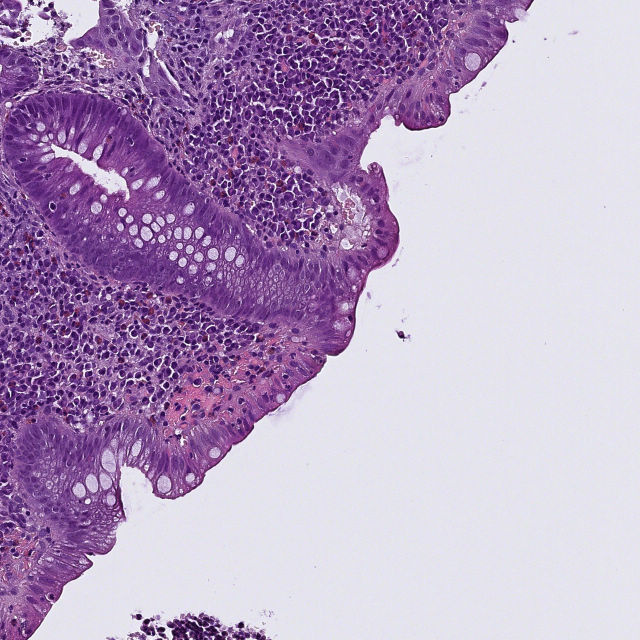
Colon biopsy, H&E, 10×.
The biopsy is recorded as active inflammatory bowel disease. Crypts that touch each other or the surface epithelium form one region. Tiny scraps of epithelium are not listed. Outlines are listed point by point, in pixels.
Epithelium:
(5, 45) (0, 45) (0, 103) (31, 87) (38, 75) (27, 56)
(534, 0) (486, 0) (429, 82) (405, 85) (381, 97) (362, 124) (311, 151) (311, 166) (329, 182) (347, 187) (367, 221) (357, 247) (330, 256) (266, 247) (178, 174) (130, 113) (100, 95) (41, 92) (12, 108) (2, 133) (4, 157) (76, 260) (123, 283) (198, 298) (229, 316) (296, 327) (305, 340) (265, 384) (235, 401) (216, 421) (187, 428) (172, 439) (134, 415) (113, 416) (88, 431) (52, 419) (28, 424) (18, 438) (15, 474) (52, 534) (20, 597) (12, 604) (0, 603) (0, 639) (28, 639) (64, 587) (91, 566) (90, 557) (113, 548) (124, 508) (122, 467) (139, 470) (161, 499) (186, 495) (256, 423) (314, 378) (328, 356) (347, 348) (369, 274) (389, 262) (400, 242) (382, 168) (376, 162) (361, 166) (371, 134) (386, 117) (413, 132) (444, 124) (452, 109) (450, 96) (496, 57) (509, 38) (506, 24) (517, 21); excluding (52, 147) (56, 146) (63, 150) (73, 152) (83, 159) (94, 162) (100, 169) (106, 172) (115, 172) (125, 181) (126, 189) (119, 189) (109, 192) (107, 188) (96, 181) (93, 175) (86, 173) (68, 156) (57, 156)
(0, 0) (0, 20) (11, 28) (16, 27) (17, 20) (22, 10) (20, 3) (17, 0)
(99, 0) (97, 24) (74, 44) (111, 56) (123, 70) (142, 81) (153, 101) (176, 99) (179, 91) (149, 48) (143, 32) (117, 9) (113, 0)
Epithelium makes up about 40% of the tissue, in 4 regions, 4 cut by the border.